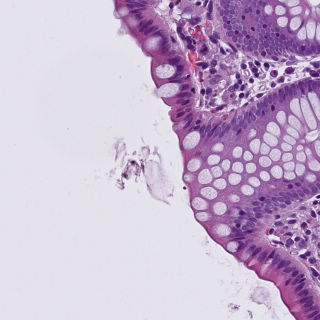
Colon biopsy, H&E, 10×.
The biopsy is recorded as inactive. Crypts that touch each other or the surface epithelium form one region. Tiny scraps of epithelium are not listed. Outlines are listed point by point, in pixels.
Epithelium:
(114, 0) (117, 18) (150, 59) (155, 89) (169, 108) (196, 220) (226, 252) (270, 282) (295, 319) (319, 319) (315, 285) (293, 257) (267, 240) (274, 218) (319, 194) (319, 79) (286, 84) (230, 112) (205, 111) (191, 68) (159, 14) (162, 0)
(217, 0) (221, 33) (231, 47) (269, 60) (319, 54) (319, 0)
Epithelium makes up about 65% of the tissue, in 2 regions, 2 cut by the border.